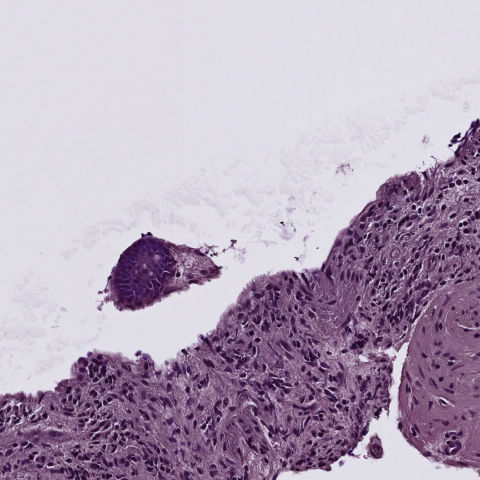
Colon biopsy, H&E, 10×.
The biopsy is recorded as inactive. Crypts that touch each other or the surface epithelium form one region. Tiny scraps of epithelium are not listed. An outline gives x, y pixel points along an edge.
Epithelium:
167,242 144,237 121,256 110,282 113,297 120,306 141,309 169,292 178,264
Epithelium makes up under 5% of the tissue, in 1 region.